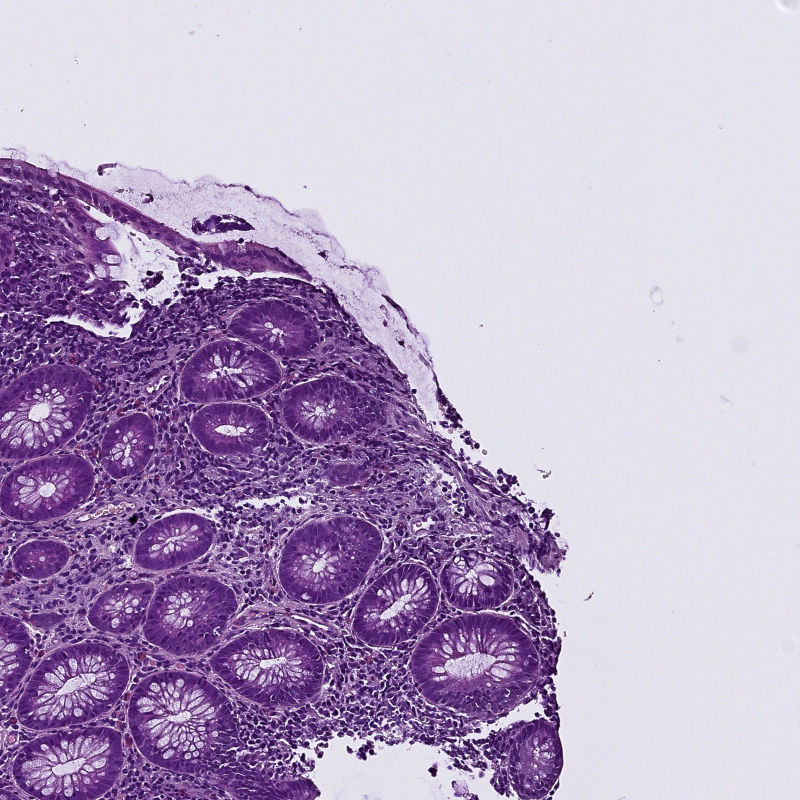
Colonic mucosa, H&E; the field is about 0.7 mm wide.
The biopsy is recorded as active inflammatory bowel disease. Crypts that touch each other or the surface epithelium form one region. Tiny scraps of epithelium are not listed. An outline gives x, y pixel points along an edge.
Epithelium:
(0, 157) (0, 178) (26, 182) (35, 189) (57, 190) (62, 195) (87, 250) (86, 264) (93, 276) (90, 298) (108, 309) (116, 308) (119, 291) (123, 287) (122, 282) (112, 275) (112, 270) (121, 266) (123, 259) (111, 237) (101, 233) (107, 225) (90, 213) (92, 208) (118, 223) (131, 226) (149, 237) (165, 242) (176, 250) (242, 273) (294, 274) (300, 270) (294, 260) (278, 249) (242, 239) (197, 241) (73, 177) (21, 159)
(192, 232) (197, 236) (203, 234) (220, 236) (230, 232) (245, 232) (250, 229) (250, 226) (245, 222) (223, 222) (213, 216) (203, 223) (196, 224)
(76, 368) (42, 367) (0, 395) (0, 453) (13, 460) (43, 457) (13, 471) (1, 489) (2, 509) (20, 521) (62, 517) (92, 490) (95, 477) (84, 459) (44, 457) (78, 431) (90, 408) (93, 382)
(313, 322) (300, 310) (278, 300) (247, 308) (231, 324) (232, 332) (240, 341) (223, 340) (203, 348) (183, 372) (182, 391) (200, 403) (244, 399) (266, 392) (277, 384) (281, 375) (268, 353) (290, 359) (311, 355) (319, 339)
(283, 403) (288, 427) (301, 438) (319, 444) (371, 430) (384, 419) (380, 402) (339, 376) (295, 387)
(142, 414) (120, 419) (106, 431) (101, 460) (115, 478) (138, 474) (152, 457) (155, 429) (150, 419)
(194, 418) (192, 430) (201, 444) (223, 456) (249, 455) (264, 444) (269, 434) (264, 413) (244, 404) (215, 404)
(326, 474) (328, 480) (336, 486) (345, 486) (360, 480) (364, 473) (364, 469) (352, 462) (340, 461) (335, 463)
(0, 615) (0, 699) (18, 686) (31, 662) (28, 631) (20, 621)
(67, 548) (51, 540) (31, 542) (17, 552) (14, 564) (17, 570) (26, 577) (43, 579) (56, 573) (67, 563) (70, 555)
(238, 604) (233, 591) (217, 579) (184, 575) (157, 591) (147, 583) (116, 585) (96, 600) (89, 619) (113, 636) (128, 634) (142, 624) (146, 638) (176, 656) (192, 656) (216, 644)
(210, 522) (195, 513) (178, 513) (156, 522) (141, 535) (135, 548) (136, 562) (159, 572) (194, 561) (213, 542)
(211, 661) (234, 690) (269, 708) (304, 704) (316, 696) (324, 679) (325, 667) (316, 646) (288, 629) (247, 633)
(376, 528) (362, 519) (340, 516) (298, 530) (282, 552) (279, 577) (292, 598) (307, 604) (327, 605) (349, 595) (381, 551) (382, 537)
(423, 567) (406, 564) (394, 568) (373, 584) (353, 621) (359, 637) (373, 646) (388, 647) (411, 638) (431, 619) (439, 592)
(465, 615) (444, 623) (418, 645) (411, 670) (432, 703) (488, 718) (517, 705) (534, 683) (539, 660) (529, 638) (509, 618)
(456, 554) (441, 573) (442, 587) (452, 604) (464, 610) (497, 606) (508, 598) (515, 579) (500, 557) (479, 548)
(121, 739) (106, 727) (45, 735) (18, 755) (13, 775) (36, 799) (96, 799) (119, 777) (124, 763)
(125, 657) (99, 643) (80, 643) (54, 652) (29, 681) (18, 705) (21, 722) (39, 731) (77, 725) (106, 713) (127, 685) (130, 668)
(133, 693) (128, 710) (130, 731) (151, 762) (177, 773) (217, 773) (238, 799) (318, 796) (319, 790) (310, 778) (277, 780) (234, 759) (241, 742) (232, 707) (205, 679) (182, 671) (165, 671) (145, 679)
(545, 720) (526, 724) (511, 741) (508, 770) (513, 786) (520, 795) (531, 799) (549, 792) (564, 765) (560, 737)
Epithelium makes up about 40% of the tissue, in 21 regions, 6 cut by the border.